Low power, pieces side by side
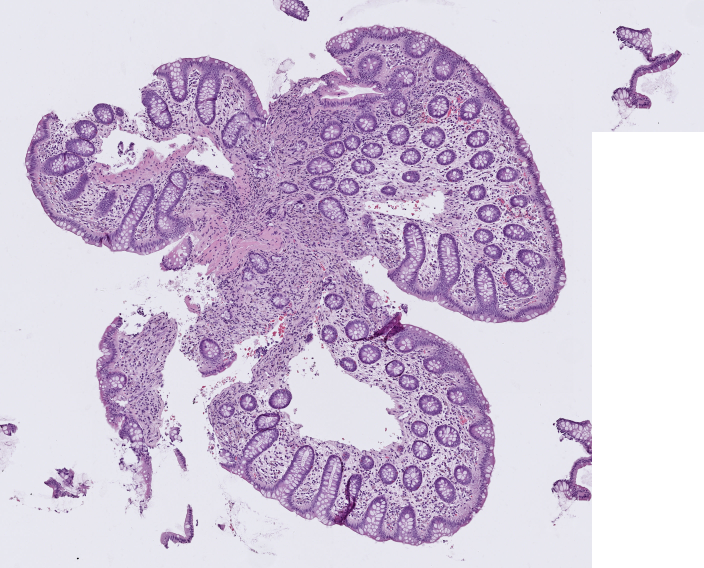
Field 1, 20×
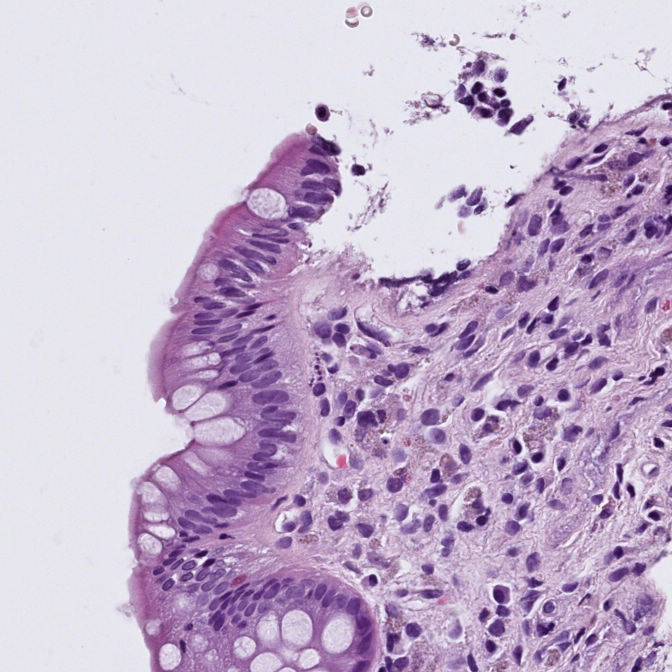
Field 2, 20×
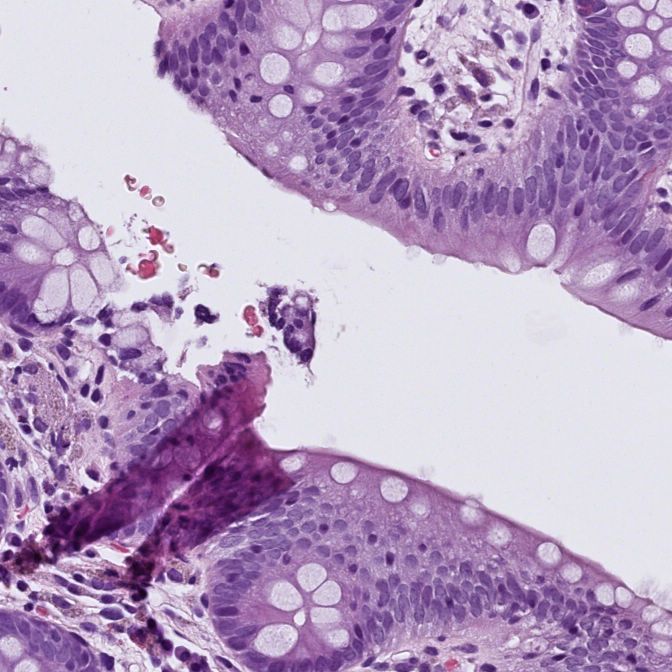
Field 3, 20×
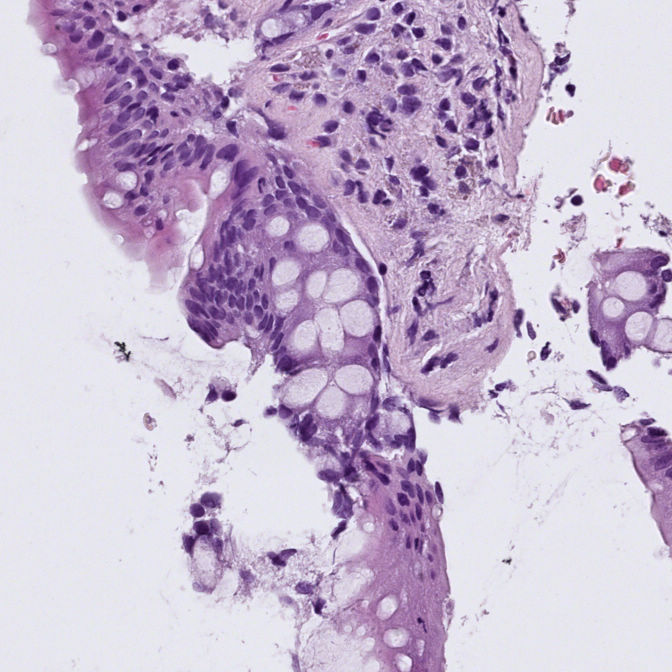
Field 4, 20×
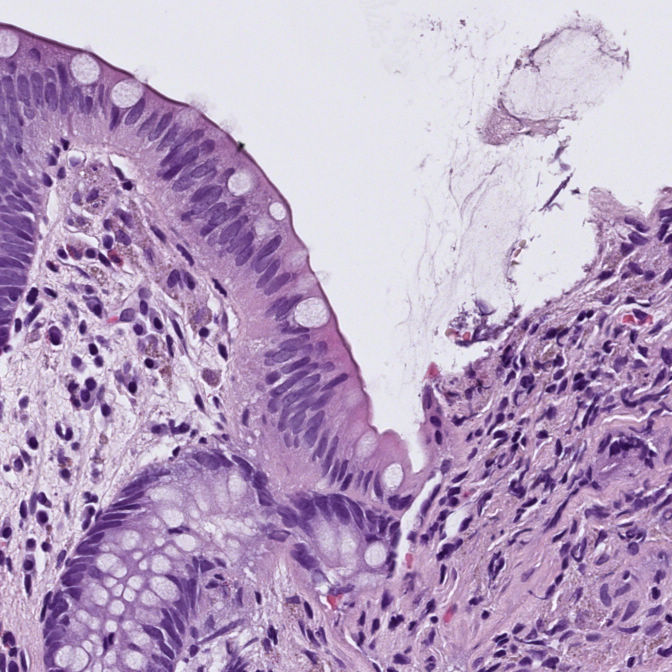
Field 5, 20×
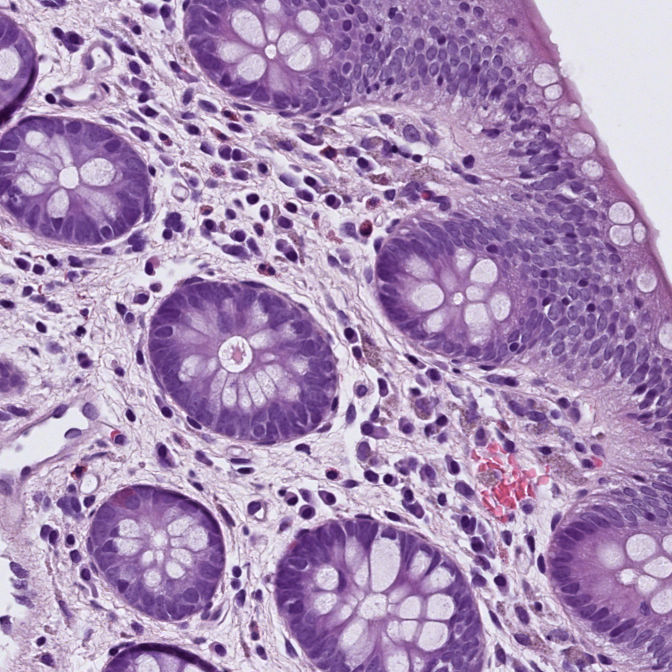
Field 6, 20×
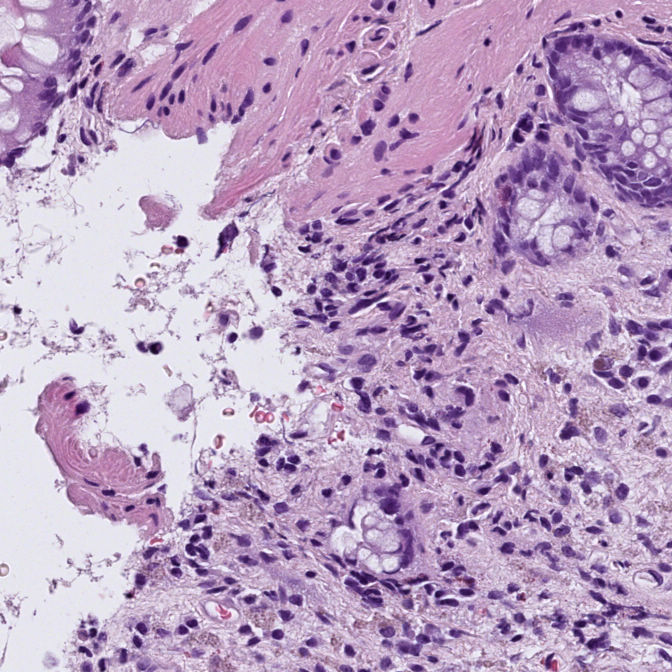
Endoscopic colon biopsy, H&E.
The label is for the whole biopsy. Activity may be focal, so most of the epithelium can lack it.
No active colitis: no neutrophils within the epithelium.